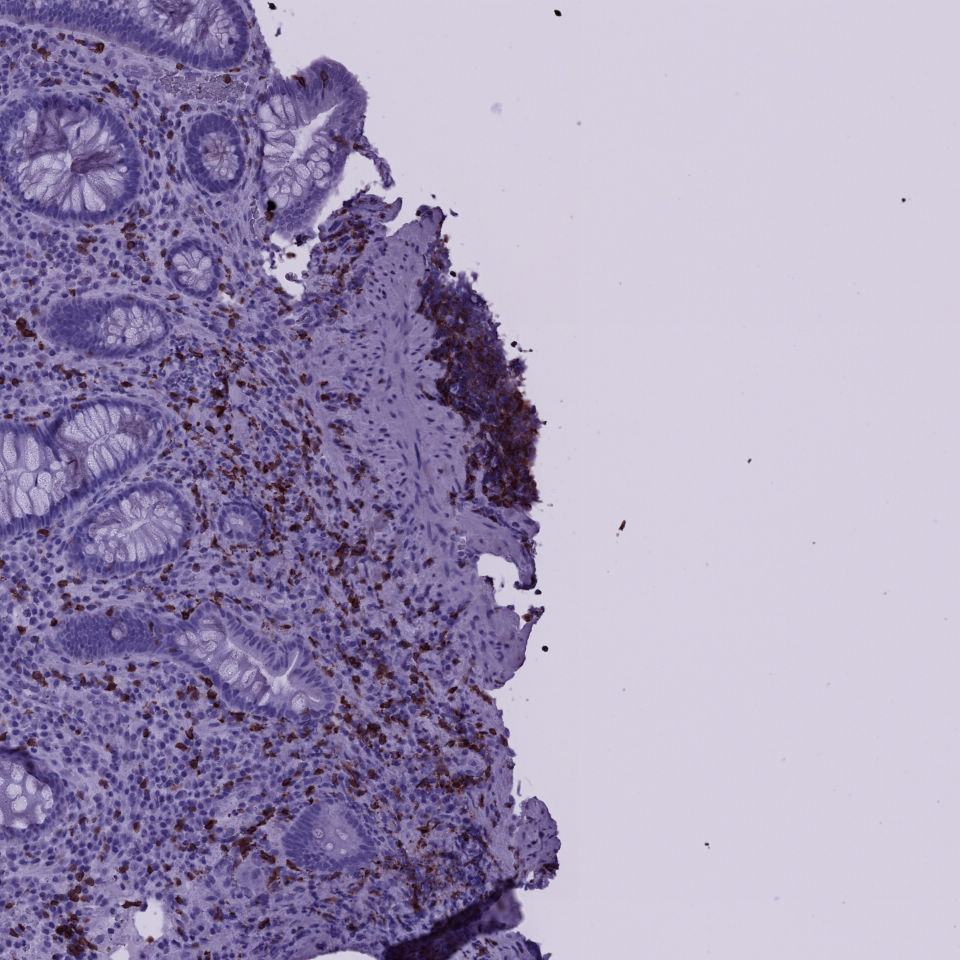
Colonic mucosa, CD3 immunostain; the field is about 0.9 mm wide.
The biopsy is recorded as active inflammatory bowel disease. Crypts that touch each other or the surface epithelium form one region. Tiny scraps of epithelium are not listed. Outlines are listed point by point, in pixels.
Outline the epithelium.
(0, 112) (0, 181) (31, 212) (59, 223) (103, 224) (137, 197) (141, 155) (105, 105) (39, 94)
(0, 0) (0, 21) (90, 36) (197, 71) (239, 67) (251, 48) (239, 0)
(208, 114) (192, 125) (185, 144) (185, 160) (198, 184) (212, 193) (227, 193) (234, 190) (244, 176) (244, 147) (231, 121) (220, 115)
(332, 60) (278, 79) (248, 102) (261, 157) (258, 204) (267, 231) (282, 239) (314, 225) (341, 181) (364, 118) (362, 87)
(175, 244) (164, 257) (166, 272) (174, 285) (196, 299) (215, 295) (224, 279) (220, 258) (201, 239) (187, 238)
(172, 323) (155, 303) (122, 294) (60, 300) (39, 318) (39, 331) (90, 359) (130, 360) (163, 344)
(165, 413) (123, 397) (95, 397) (41, 425) (1, 420) (0, 540) (49, 527) (145, 465) (163, 445)
(188, 501) (162, 481) (120, 490) (75, 529) (68, 565) (81, 575) (111, 578) (174, 561) (195, 534)
(222, 507) (217, 514) (217, 527) (225, 539) (237, 545) (252, 545) (263, 537) (266, 521) (260, 511) (245, 503)
(46, 640) (51, 651) (79, 663) (168, 656) (203, 675) (230, 706) (301, 726) (327, 720) (337, 703) (328, 674) (303, 641) (252, 628) (218, 603) (179, 621) (115, 605) (66, 618)
(0, 744) (0, 850) (50, 834) (68, 811) (60, 778) (27, 750)
(322, 798) (282, 839) (287, 859) (296, 867) (322, 873) (355, 872) (377, 857) (371, 833) (342, 798)
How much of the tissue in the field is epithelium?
About 25%.